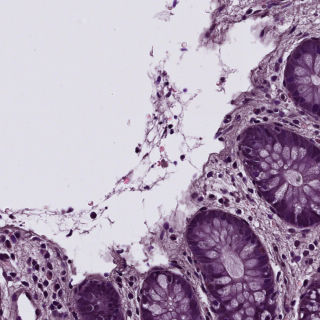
Colon biopsy, H&E, 10×.
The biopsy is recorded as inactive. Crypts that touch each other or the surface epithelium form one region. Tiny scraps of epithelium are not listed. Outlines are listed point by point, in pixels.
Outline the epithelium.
(248, 128) (239, 152) (259, 196) (289, 225) (319, 225) (319, 147) (276, 123)
(309, 39) (287, 60) (284, 85) (295, 105) (319, 119) (319, 40)
(198, 212) (188, 222) (185, 240) (216, 319) (277, 319) (275, 274) (259, 237) (231, 213)
(76, 290) (74, 303) (81, 319) (125, 319) (120, 296) (108, 281) (93, 277) (83, 282)
(148, 274) (140, 292) (141, 319) (203, 319) (195, 289) (187, 279) (164, 267) (153, 269)
(319, 274) (310, 282) (300, 299) (298, 319) (319, 319)
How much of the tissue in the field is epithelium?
About 35%.